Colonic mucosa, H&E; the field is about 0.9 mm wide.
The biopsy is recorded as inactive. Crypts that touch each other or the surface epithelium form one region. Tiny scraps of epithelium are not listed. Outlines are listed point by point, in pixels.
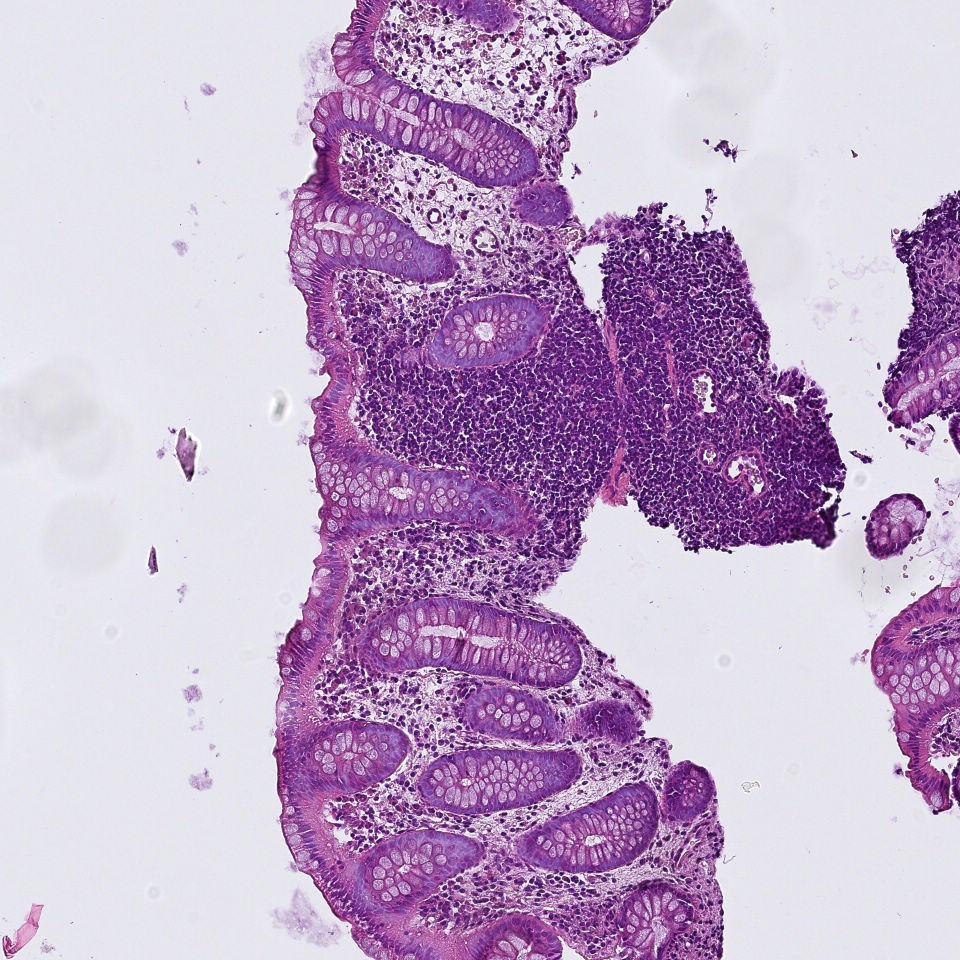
Epithelium makes up about 40% of the tissue, in 15 regions, 6 cut by the border.
Epithelium:
356,0 348,27 331,49 344,88 318,102 310,123 316,158 293,202 289,245 306,303 306,340 323,357 322,372 329,380 312,404 315,424 309,439 316,488 323,499 321,552 314,561 301,619 277,657 282,686 275,706 274,755 281,826 300,869 374,959 562,959 557,933 525,913 452,941 410,926 423,900 481,861 484,850 475,839 436,829 414,830 344,861 338,859 335,839 322,821 329,799 384,781 411,746 406,734 388,723 312,724 304,718 307,692 335,636 349,551 363,538 412,522 472,526 507,538 525,536 530,529 529,511 518,496 454,470 421,469 378,452 358,437 350,421 357,380 336,311 334,286 340,272 371,269 407,283 431,285 449,279 456,262 444,246 342,188 344,138 366,135 423,156 486,189 519,187 541,167 532,142 510,124 476,106 433,97 390,74 376,58 375,37 392,0
416,0 438,6 465,23 480,26 489,32 508,30 515,23 517,16 502,0
561,0 595,29 618,41 641,35 653,17 653,0
516,200 516,210 520,217 538,227 552,227 565,221 573,209 566,191 549,183 527,188
548,314 523,295 496,295 457,305 435,335 434,353 444,365 461,369 519,358 541,336
959,331 945,336 918,361 899,367 884,393 893,424 910,427 959,397
918,497 910,493 895,494 883,500 872,512 865,528 865,537 873,556 884,560 898,555 920,533 927,523 928,515
358,641 360,662 371,672 447,668 541,690 571,683 583,663 560,624 460,596 389,607 370,619
959,577 904,608 871,651 872,673 892,704 897,741 908,758 907,775 924,801 941,812 959,806 959,759 950,775 931,764 933,729 959,708 959,636 922,645 907,638 936,619 959,616
418,790 426,802 455,815 517,810 568,789 583,761 571,750 474,748 434,761
465,700 465,717 480,733 529,744 543,744 557,736 558,719 551,707 524,690 509,686 479,688
574,721 578,732 619,745 634,739 641,726 635,711 618,701 596,702 584,708
690,761 675,769 663,792 664,811 678,823 691,823 705,812 716,791 707,770
658,798 642,782 627,784 538,826 518,842 517,851 530,865 557,873 595,874 630,864 655,836
688,894 663,881 642,883 624,901 614,922 619,958 662,959 670,942 693,928 695,912